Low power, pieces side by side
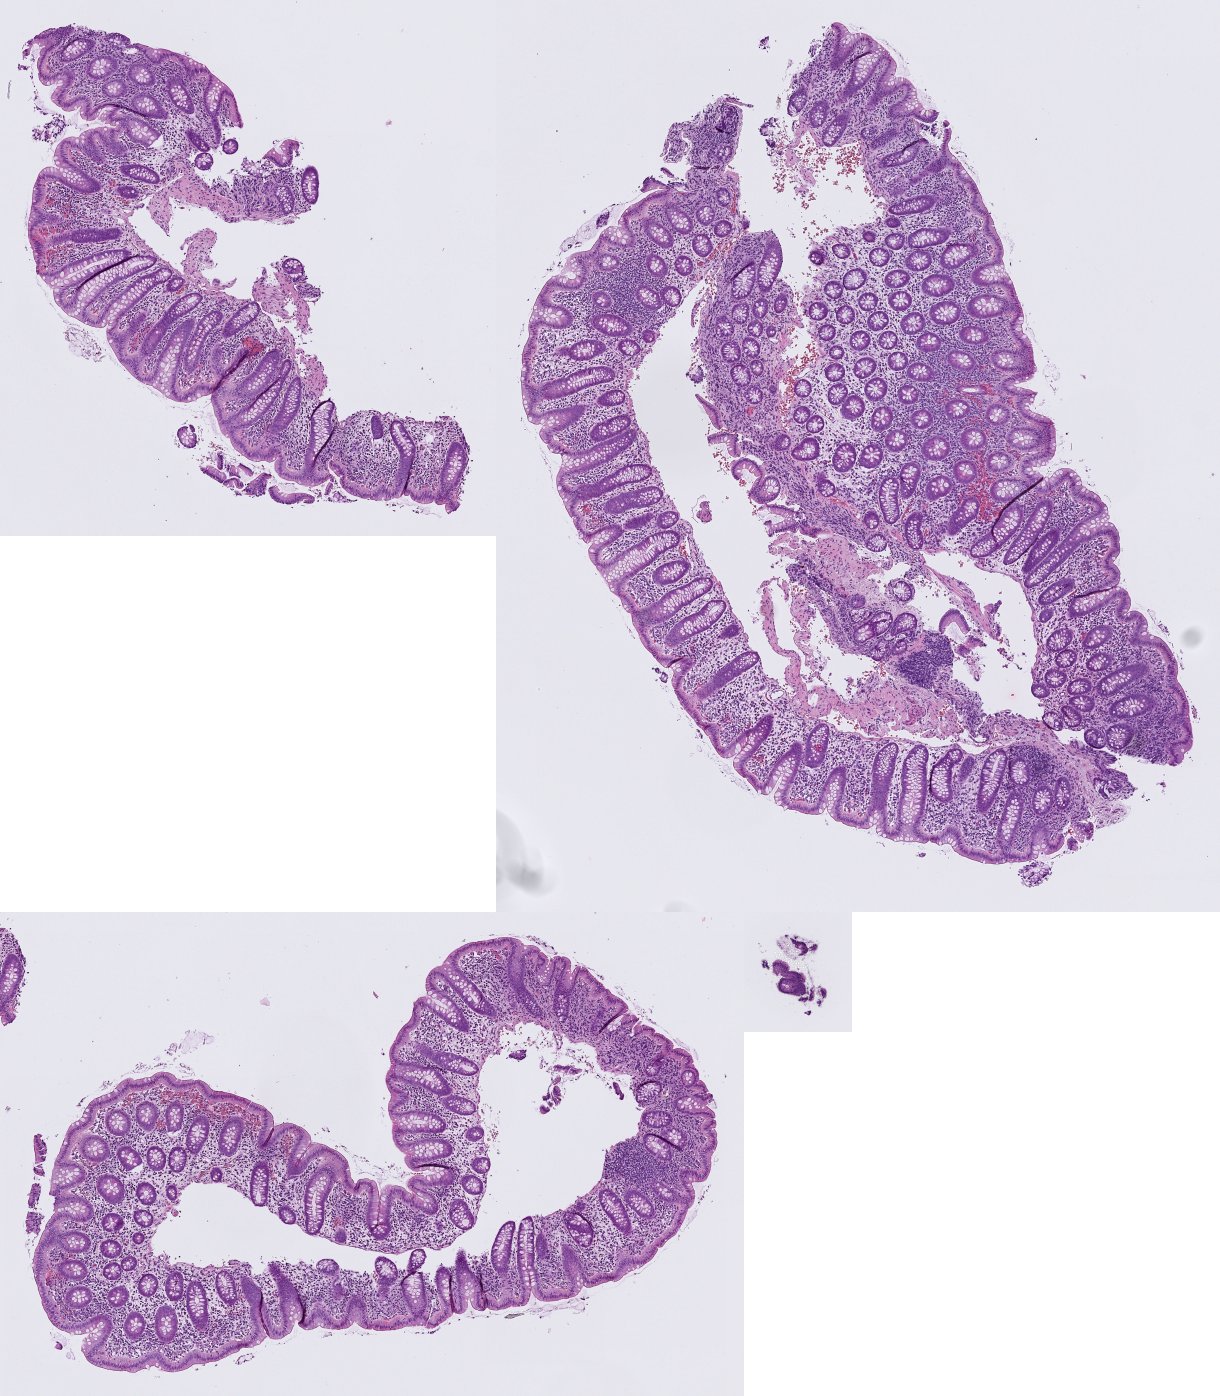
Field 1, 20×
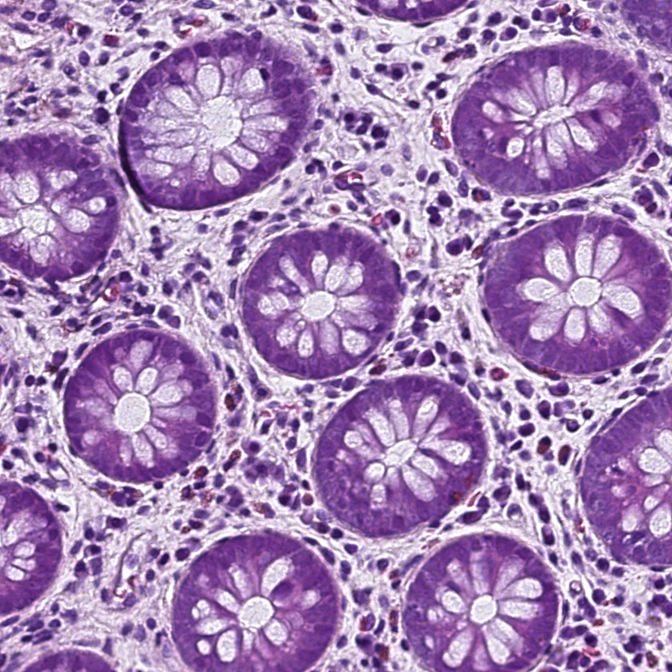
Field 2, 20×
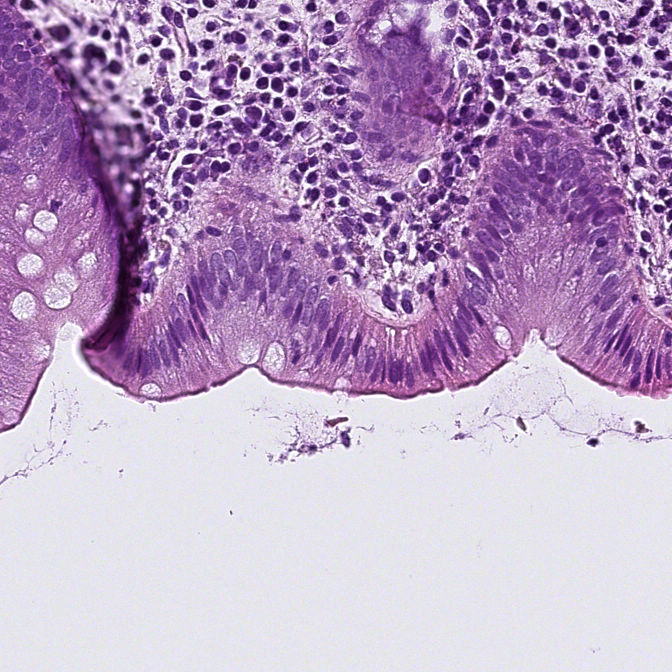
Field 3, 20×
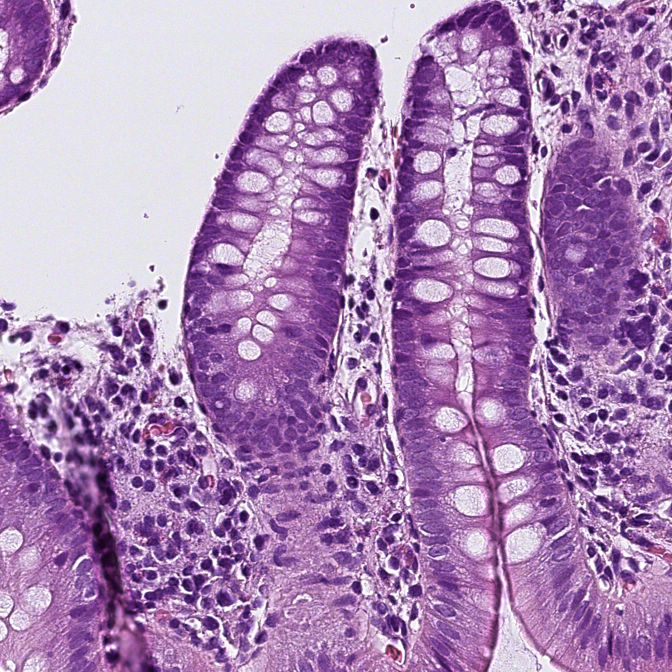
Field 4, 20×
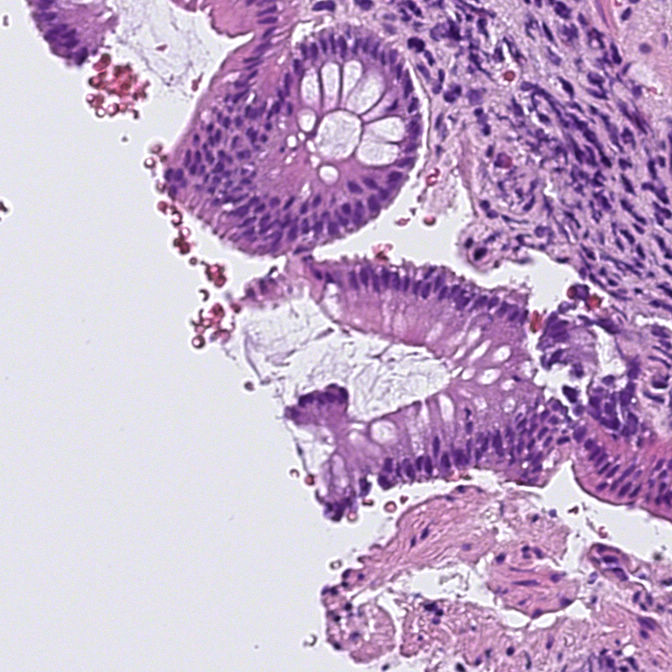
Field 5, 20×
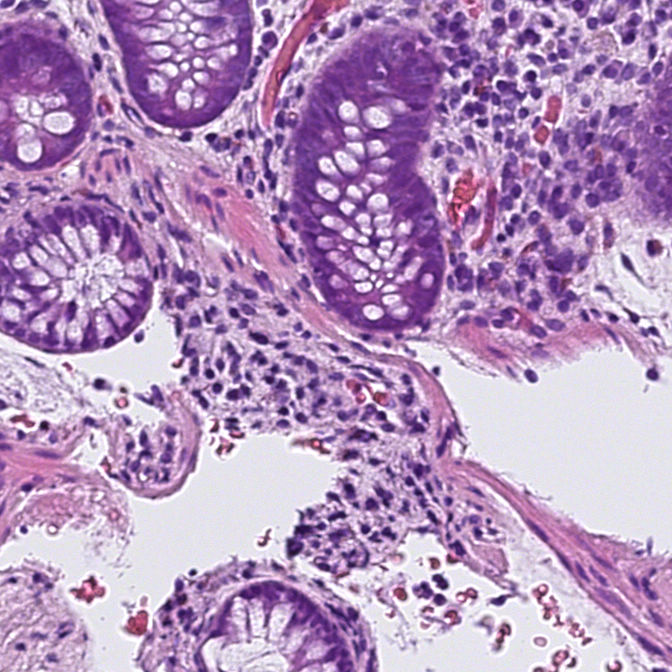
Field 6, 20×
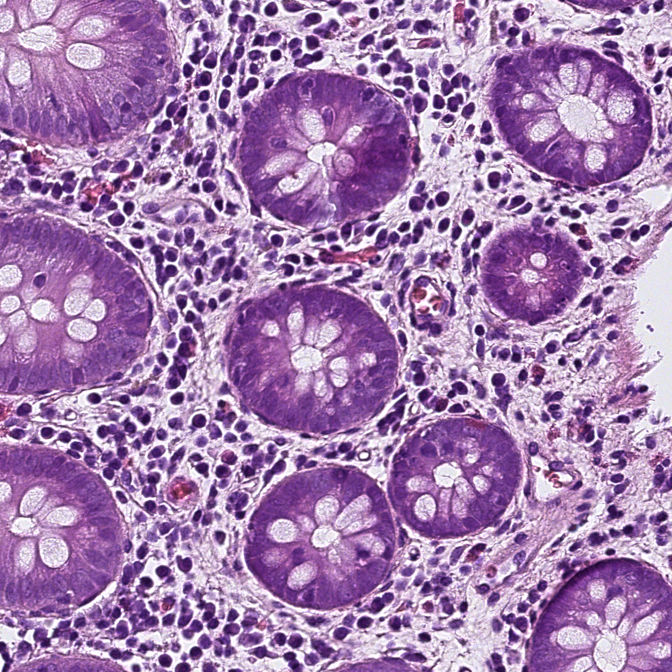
Endoscopic colon biopsy, H&E.
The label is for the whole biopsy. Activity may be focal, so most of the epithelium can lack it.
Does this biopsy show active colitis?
No active colitis: no neutrophils within the epithelium.